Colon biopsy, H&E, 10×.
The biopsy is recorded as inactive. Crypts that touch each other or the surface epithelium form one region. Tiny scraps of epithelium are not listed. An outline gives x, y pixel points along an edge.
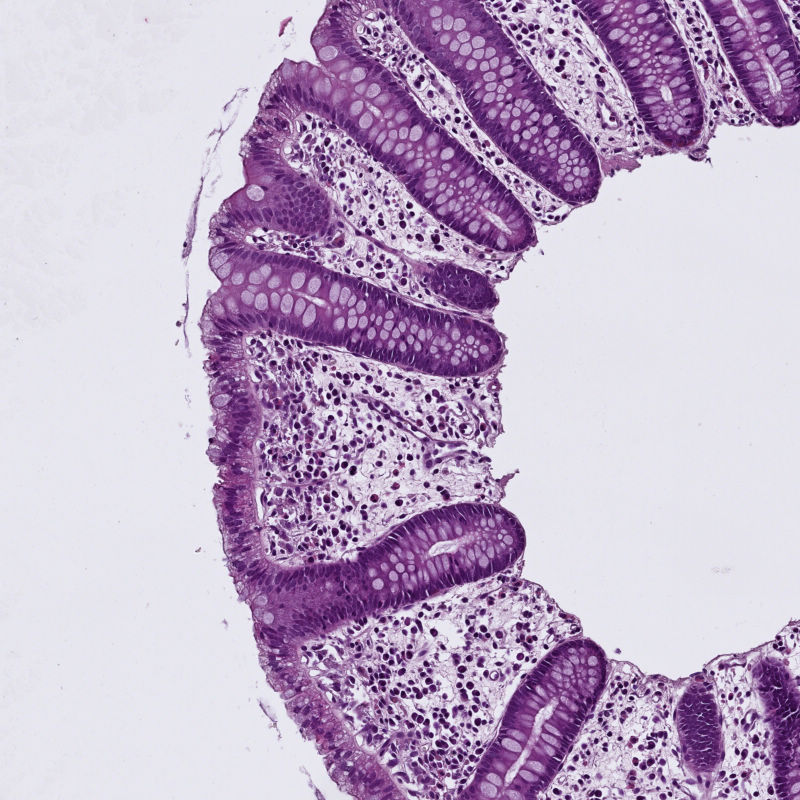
Epithelium:
(330, 0) (310, 38) (316, 62) (286, 60) (272, 76) (247, 136) (245, 183) (209, 225) (208, 265) (220, 284) (199, 325) (215, 413) (209, 450) (220, 480) (214, 501) (230, 573) (289, 715) (317, 743) (332, 780) (355, 799) (410, 799) (315, 687) (302, 648) (358, 620) (503, 571) (524, 552) (525, 531) (498, 503) (461, 502) (395, 526) (355, 558) (294, 567) (272, 560) (256, 498) (263, 413) (247, 339) (273, 331) (443, 378) (488, 372) (504, 356) (504, 345) (485, 323) (416, 306) (307, 258) (260, 249) (248, 236) (273, 230) (336, 248) (343, 243) (345, 228) (330, 197) (287, 161) (296, 121) (316, 114) (458, 234) (502, 255) (534, 243) (531, 215) (365, 54) (356, 24) (372, 11) (397, 22) (451, 81) (495, 145) (551, 193) (582, 203) (598, 194) (603, 177) (595, 149) (478, 0)
(572, 0) (607, 49) (653, 138) (676, 150) (693, 144) (705, 124) (705, 103) (686, 45) (660, 0)
(700, 0) (754, 109) (779, 127) (796, 124) (799, 51) (778, 1)
(416, 269) (429, 288) (460, 307) (479, 312) (497, 302) (492, 285) (476, 271) (452, 262) (424, 264)
(595, 642) (573, 638) (558, 645) (526, 677) (509, 701) (473, 781) (457, 799) (538, 799) (549, 787) (607, 685) (610, 667)
(694, 682) (677, 705) (674, 721) (684, 763) (705, 784) (724, 757) (723, 723) (710, 687) (704, 682)
(767, 658) (751, 674) (772, 730) (777, 799) (799, 799) (799, 691) (789, 671) (774, 658)
Epithelium makes up about 50% of the tissue, in 7 regions, 5 cut by the border.